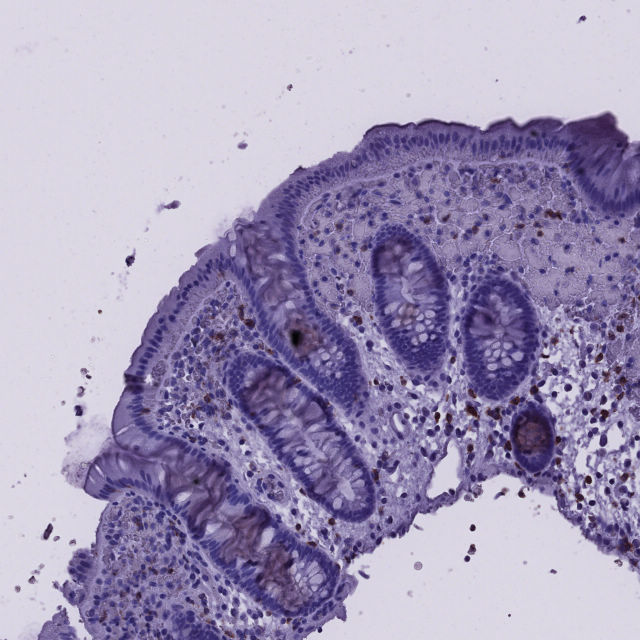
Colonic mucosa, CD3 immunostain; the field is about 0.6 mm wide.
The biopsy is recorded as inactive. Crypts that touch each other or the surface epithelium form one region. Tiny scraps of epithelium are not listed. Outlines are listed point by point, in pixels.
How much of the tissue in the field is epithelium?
About 40%.
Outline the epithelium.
639,142 631,142 609,115 573,123 508,119 486,129 427,119 377,125 352,151 300,168 251,218 238,219 203,248 161,301 124,373 103,450 77,471 82,488 103,501 130,489 155,498 185,523 223,575 277,615 305,616 326,605 339,580 336,564 254,502 227,464 155,423 168,354 191,316 224,283 235,284 275,352 342,408 360,408 369,397 359,347 315,297 298,252 301,218 319,194 339,193 421,159 538,160 566,173 594,210 618,217 639,209
387,223 375,235 369,263 376,316 402,363 416,372 434,374 449,344 450,291 445,272 421,237 401,224
241,354 227,382 244,416 325,512 346,523 367,520 377,504 373,475 324,399 283,366
499,277 477,289 461,324 469,383 487,401 512,394 526,379 539,348 539,320 529,298 512,281
532,405 511,421 511,450 524,468 536,472 549,463 555,452 555,437 550,414 542,407
78,639 69,617 62,612 43,627 38,639
87,548 82,548 72,555 67,565 69,578 63,583 55,581 52,584 67,602 77,609 82,608 89,599 92,584 99,570 98,559
173,612 172,626 180,639 224,639 194,612 180,607